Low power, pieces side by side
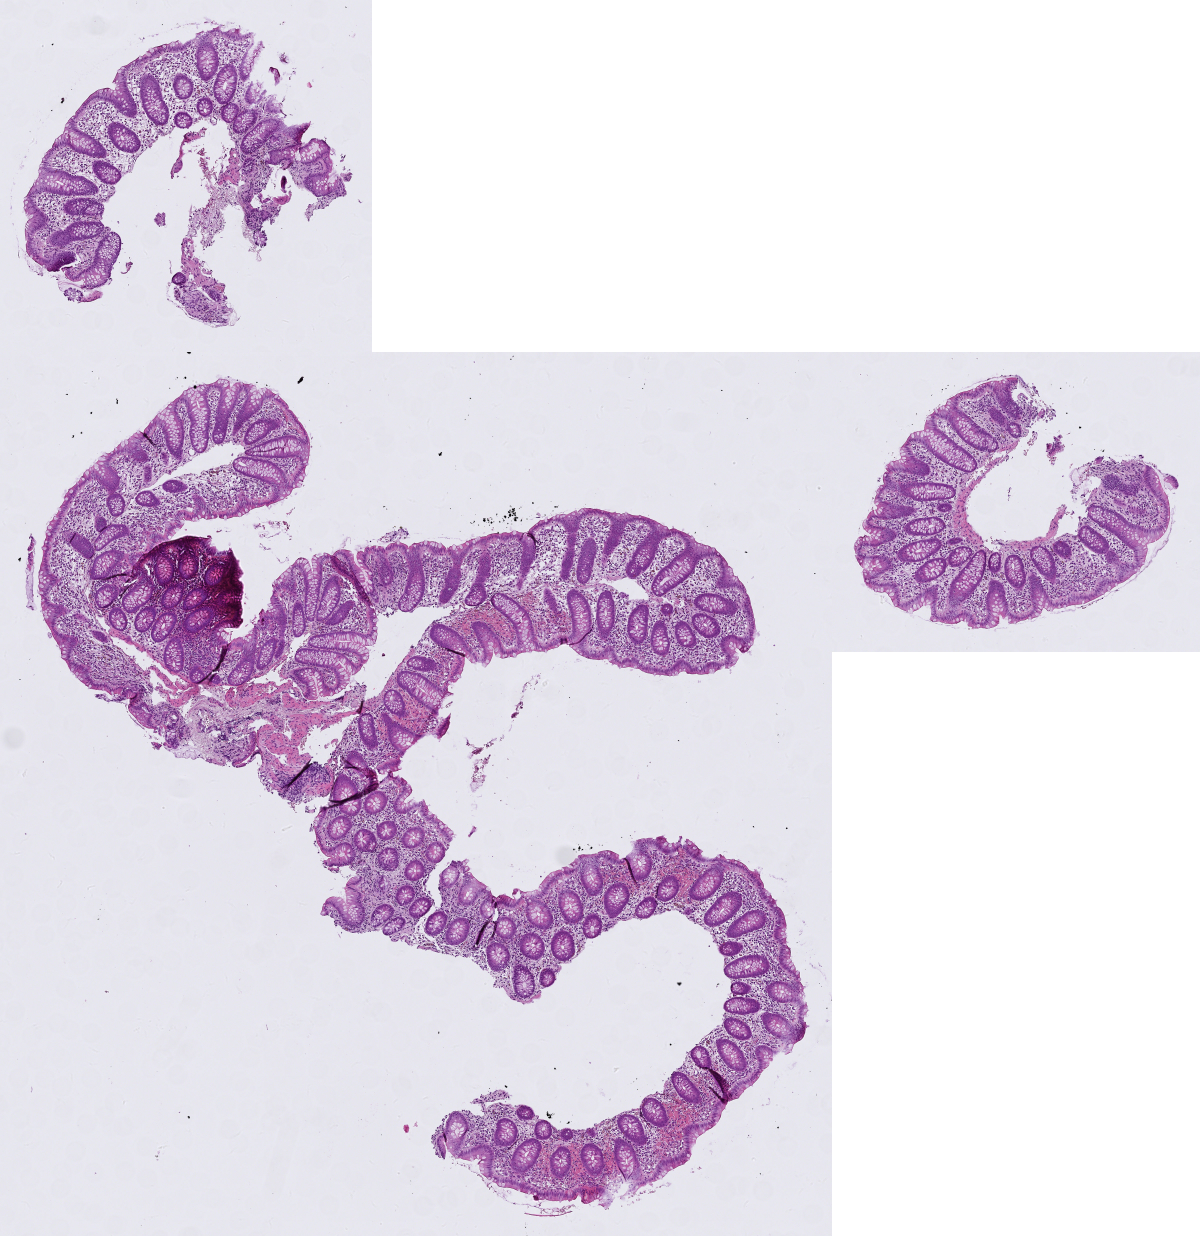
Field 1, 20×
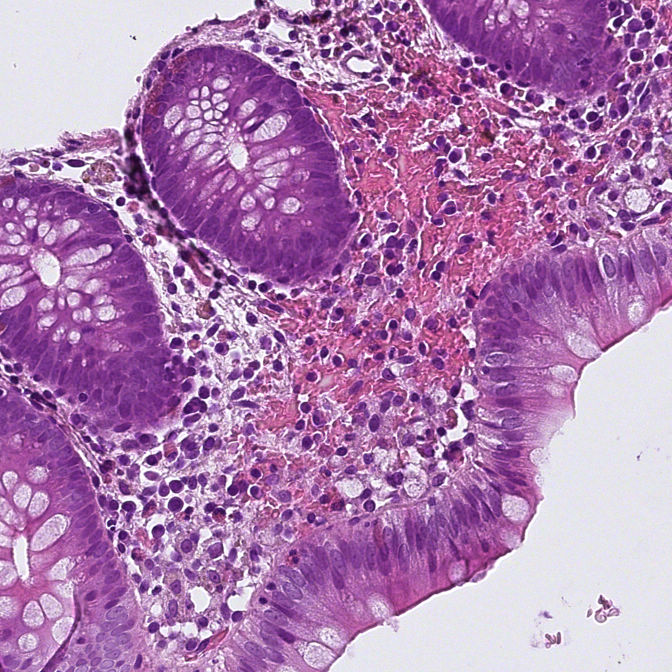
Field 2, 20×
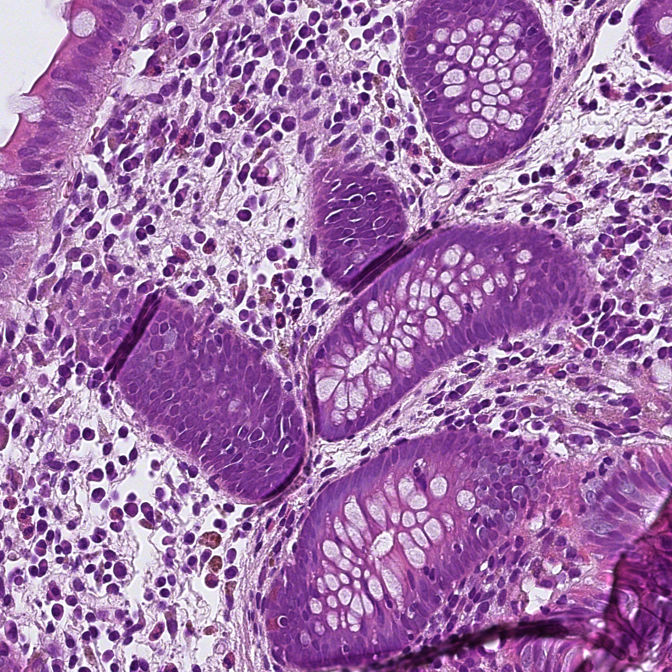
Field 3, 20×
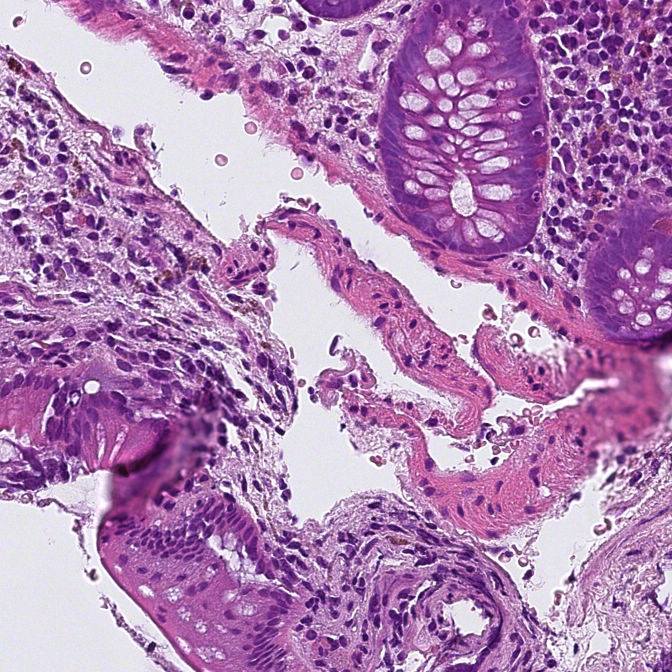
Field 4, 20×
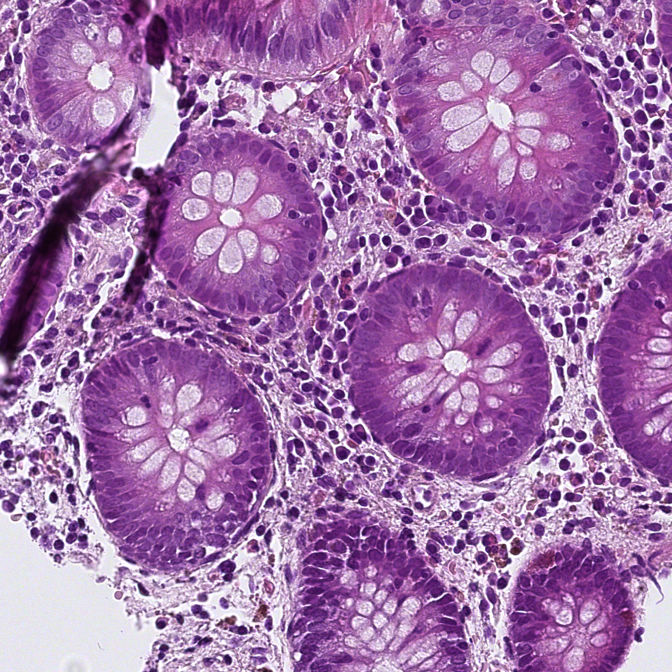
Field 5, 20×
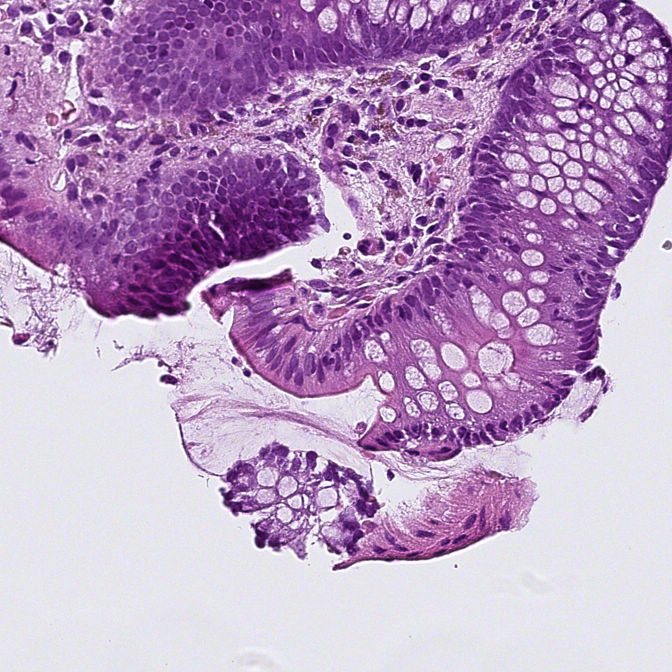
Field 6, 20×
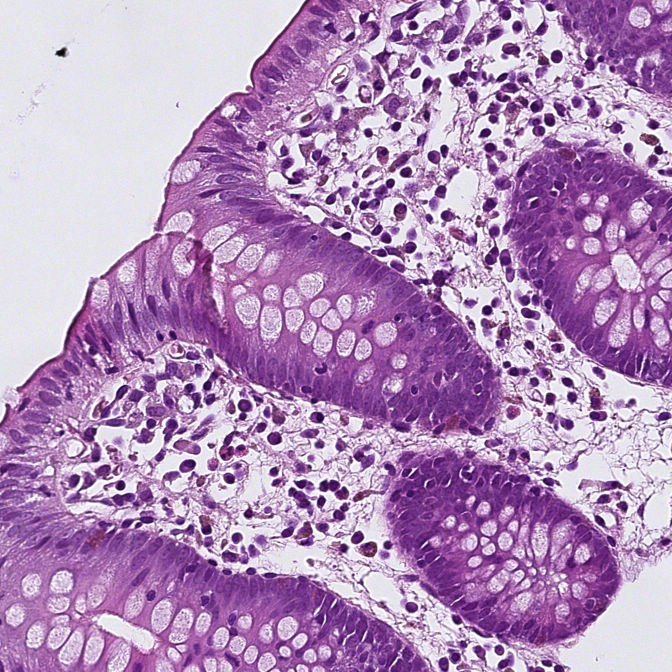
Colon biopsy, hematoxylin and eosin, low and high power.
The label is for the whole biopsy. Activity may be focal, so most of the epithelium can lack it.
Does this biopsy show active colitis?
Colonic mucosa without active inflammation.